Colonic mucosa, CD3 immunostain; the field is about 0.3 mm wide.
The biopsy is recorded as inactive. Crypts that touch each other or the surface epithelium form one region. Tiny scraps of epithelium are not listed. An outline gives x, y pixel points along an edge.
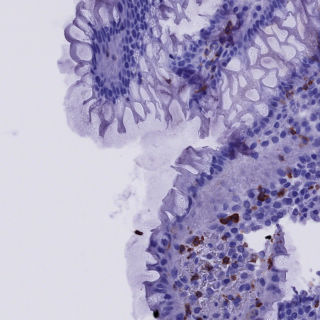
Epithelium makes up about 60% of the tissue, in 2 regions, 2 cut by the border.
Epithelium:
(319, 0) (271, 0) (207, 76) (198, 57) (236, 0) (83, 0) (68, 20) (67, 112) (77, 133) (119, 147) (141, 132) (176, 134) (192, 125) (198, 138) (214, 141) (179, 156) (157, 225) (127, 251) (131, 284) (153, 319) (191, 319) (170, 278) (173, 247) (209, 190) (319, 64)
(282, 230) (276, 232) (271, 254) (268, 258) (269, 284) (264, 300) (259, 307) (253, 309) (241, 319) (259, 319) (265, 315) (265, 312) (272, 307) (275, 301) (283, 298) (286, 293) (289, 274) (295, 266) (295, 262) (292, 259) (293, 248)